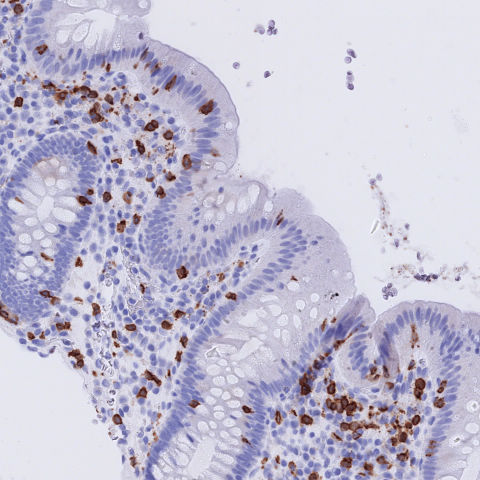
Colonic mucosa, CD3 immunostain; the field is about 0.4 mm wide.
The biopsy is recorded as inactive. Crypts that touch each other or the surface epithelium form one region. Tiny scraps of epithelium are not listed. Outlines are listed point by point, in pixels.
Epithelium:
38,0 23,44 40,75 132,73 189,125 179,168 144,218 150,267 183,281 267,244 187,343 143,479 247,479 266,446 271,404 317,357 338,354 351,380 375,386 398,377 416,350 436,384 420,479 460,479 479,449 479,312 416,299 377,315 362,294 342,305 354,279 338,232 298,195 235,172 240,117 207,65 150,36 152,0; excluding 211,440 214,444 215,454 212,457 209,467 196,479 187,470 188,465 202,441; excluding 114,14 116,16 114,29 111,32 106,30 104,31 101,40 99,42 96,42 92,46 85,44 85,39 89,33 89,29 92,23 90,19 86,18 78,24 66,25 62,23 62,21 70,14 84,14 95,9 100,9
73,133 33,147 0,195 0,305 20,324 48,317 61,300 95,213 101,154
Epithelium makes up about 55% of the tissue, in 2 regions, 2 cut by the border.